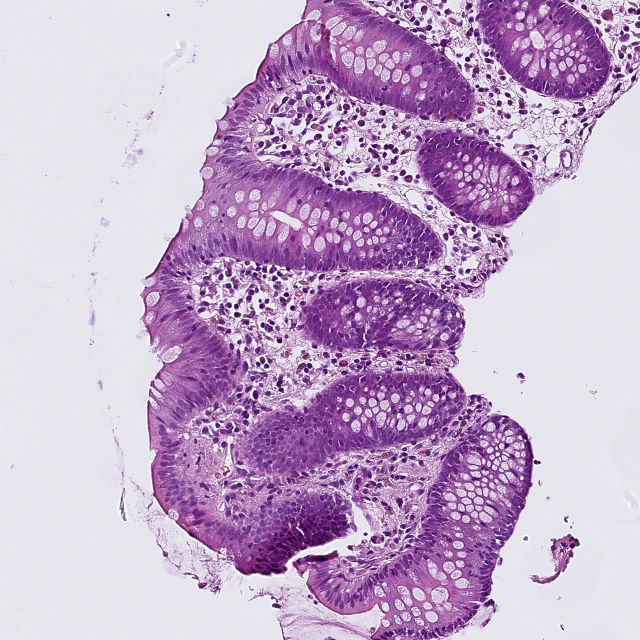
Colon biopsy, H&E, 10×.
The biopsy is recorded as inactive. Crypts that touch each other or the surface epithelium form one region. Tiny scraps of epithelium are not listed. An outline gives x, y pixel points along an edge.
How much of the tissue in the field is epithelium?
About 60%.
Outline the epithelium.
361,0 307,0 302,20 271,46 217,122 202,194 143,294 152,342 162,356 176,352 162,363 147,405 153,493 192,538 246,575 279,574 299,551 344,537 352,509 339,494 307,492 269,500 231,521 203,497 186,433 235,386 239,361 197,313 192,280 222,258 318,273 422,269 444,251 425,221 384,195 340,190 305,171 261,162 249,142 253,127 289,84 311,73 359,99 440,121 462,120 476,102 447,57
481,0 478,22 520,84 567,101 588,99 602,88 612,58 585,16 562,0
427,135 416,160 427,185 457,215 480,226 499,228 515,221 530,206 534,187 513,158 459,131 436,130
466,396 455,379 439,373 351,375 302,407 261,418 240,451 263,475 294,474 339,455 426,439 455,418
465,321 452,301 401,278 369,279 317,295 304,310 302,330 333,351 381,347 421,353 454,345
516,421 493,415 445,456 421,532 394,561 363,578 346,576 336,550 293,561 317,599 346,616 376,606 382,620 371,639 441,639 465,627 490,595 532,486 533,447